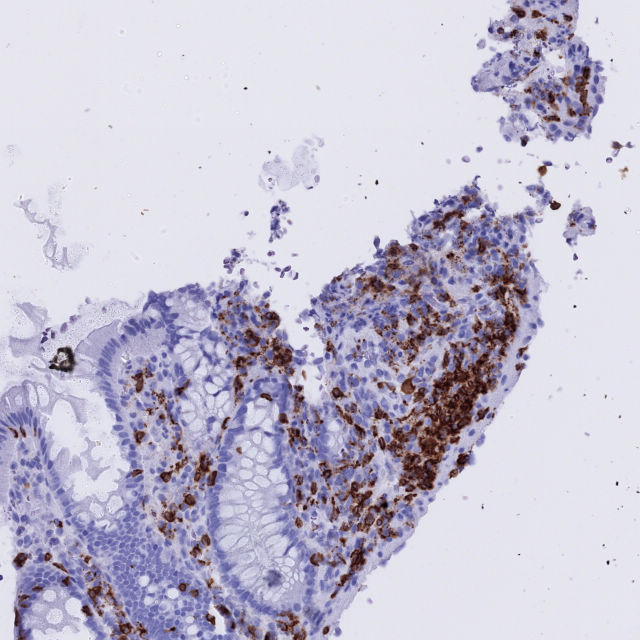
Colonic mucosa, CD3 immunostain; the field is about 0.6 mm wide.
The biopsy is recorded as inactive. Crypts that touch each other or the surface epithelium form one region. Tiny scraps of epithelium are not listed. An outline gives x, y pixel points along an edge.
Epithelium:
0,397 0,503 12,459 36,448 63,518 105,562 143,639 232,639 216,631 210,597 147,520 150,484 119,380 127,358 164,348 172,419 205,458 217,454 206,525 220,581 259,616 322,627 328,556 304,537 287,446 293,385 259,373 234,405 233,349 211,324 204,288 152,291 137,312 60,349 41,380 26,378; excluding 67,380 82,379 91,383 90,391 97,393 104,399 108,411 115,421 111,434 117,439 116,444 119,448 121,459 129,464 127,472 121,470 118,473 119,476 115,481 117,487 105,499 101,499 95,494 77,499 78,494 74,490 75,479 73,475 76,472 83,470 92,481 96,481 106,470 101,465 102,459 95,459 91,454 97,444 88,438 85,441 87,444 86,449 79,455 71,455 67,447 63,446 59,450 54,448 57,443 54,433 46,429 49,420 48,416 52,414 58,401 65,401 69,404 76,423 83,426 87,422 87,409 90,405 86,399 72,394 71,388 65,382
320,405 311,413 312,442 317,456 331,465 346,464 355,457 355,428 338,405
20,570 15,590 14,639 36,639 35,632 47,635 65,627 76,631 80,619 66,609 72,598 81,603 83,624 93,639 109,639 91,601 71,576 40,562
Epithelium makes up about 35% of the tissue, in 3 regions, 2 cut by the border.